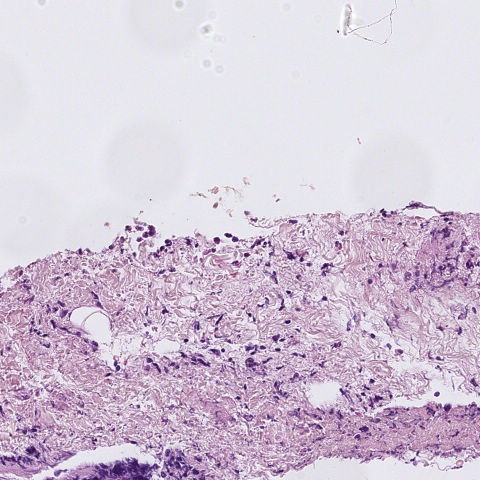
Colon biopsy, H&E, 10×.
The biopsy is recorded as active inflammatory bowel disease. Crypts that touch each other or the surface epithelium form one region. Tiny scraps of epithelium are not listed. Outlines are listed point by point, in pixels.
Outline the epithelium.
There is no epithelium in this field.